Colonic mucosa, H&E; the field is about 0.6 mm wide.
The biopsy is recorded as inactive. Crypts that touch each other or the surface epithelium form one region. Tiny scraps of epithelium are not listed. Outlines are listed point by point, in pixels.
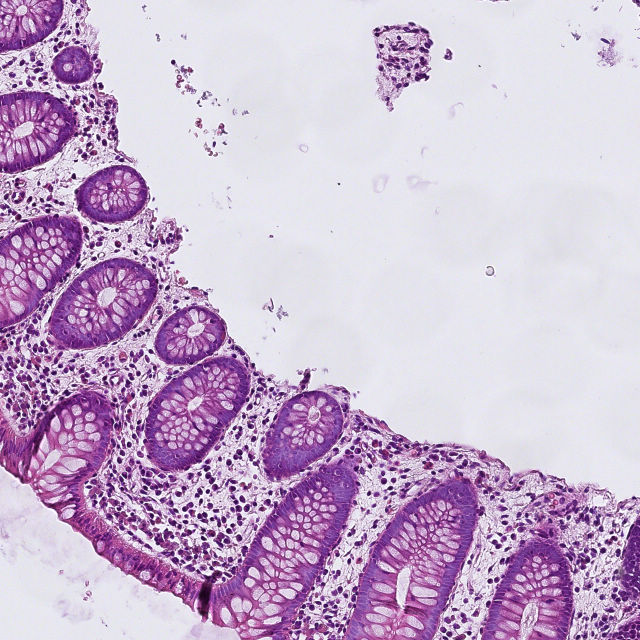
Epithelium makes up about 45% of the tissue, in 13 regions, 8 cut by the border.
Epithelium:
(74, 112) (47, 92) (0, 95) (0, 174) (21, 173) (52, 160) (76, 131)
(0, 54) (27, 49) (48, 37) (59, 24) (64, 0) (0, 0)
(66, 48) (54, 59) (53, 72) (60, 81) (76, 85) (87, 81) (92, 76) (95, 66) (88, 51) (78, 46)
(77, 220) (37, 217) (0, 241) (0, 330) (28, 317) (64, 280) (83, 246)
(126, 165) (102, 169) (79, 188) (77, 204) (91, 220) (119, 224) (130, 221) (144, 209) (150, 196) (149, 187) (137, 170)
(154, 272) (126, 257) (87, 269) (57, 302) (49, 320) (51, 334) (61, 345) (84, 351) (121, 339) (157, 299)
(204, 306) (178, 310) (162, 324) (155, 340) (156, 352) (164, 362) (194, 365) (156, 395) (145, 421) (148, 456) (169, 472) (184, 471) (203, 460) (249, 397) (249, 374) (238, 360) (229, 356) (206, 359) (223, 345) (227, 327) (218, 314)
(0, 405) (0, 464) (29, 484) (97, 554) (142, 584) (171, 593) (214, 625) (236, 630) (241, 639) (291, 639) (299, 608) (356, 502) (359, 482) (349, 467) (323, 466) (295, 486) (267, 517) (236, 574) (214, 584) (129, 544) (87, 504) (85, 483) (106, 459) (113, 436) (113, 412) (102, 395) (83, 391) (63, 400) (30, 433) (14, 429)
(332, 395) (320, 390) (305, 391) (284, 404) (262, 450) (267, 475) (278, 480) (294, 476) (334, 447) (343, 433) (345, 420)
(470, 480) (452, 477) (396, 514) (360, 575) (343, 639) (433, 639) (480, 518)
(556, 544) (537, 538) (509, 559) (481, 639) (567, 639) (576, 609) (574, 584)
(639, 617) (621, 626) (608, 639) (639, 639)
(639, 517) (629, 531) (619, 576) (622, 593) (629, 599) (639, 599)